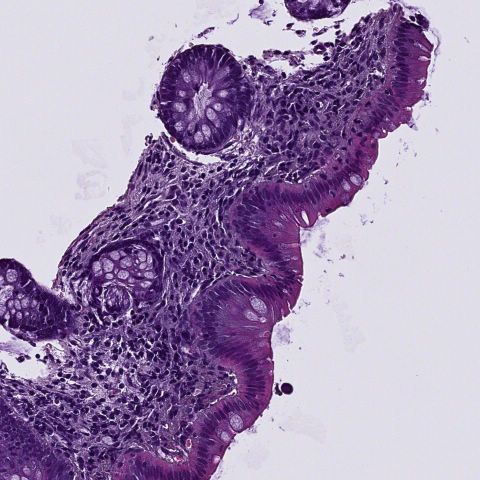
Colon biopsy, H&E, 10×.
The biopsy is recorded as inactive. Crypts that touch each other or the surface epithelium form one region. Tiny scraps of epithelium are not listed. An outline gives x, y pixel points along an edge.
Epithelium:
422,15 406,15 399,7 387,36 383,83 361,110 339,166 302,184 260,183 237,198 233,230 264,259 267,271 260,278 234,277 217,284 190,310 198,347 234,371 236,391 199,418 183,460 171,462 135,450 124,457 118,479 210,479 236,436 268,407 275,379 274,328 296,305 304,281 302,232 353,200 369,178 379,140 411,118 424,94 434,47
220,45 201,44 181,53 160,83 161,120 183,148 196,154 222,147 245,127 253,108 250,82
284,0 290,14 303,22 332,18 351,2 351,0
151,241 115,242 88,260 84,274 96,308 117,317 160,299 166,286 165,263
1,259 0,324 23,339 60,341 70,336 77,325 70,304 43,288 19,262
0,397 0,479 80,479 71,463 14,415
Epithelium makes up about 40% of the tissue, in 6 regions, 4 cut by the border.